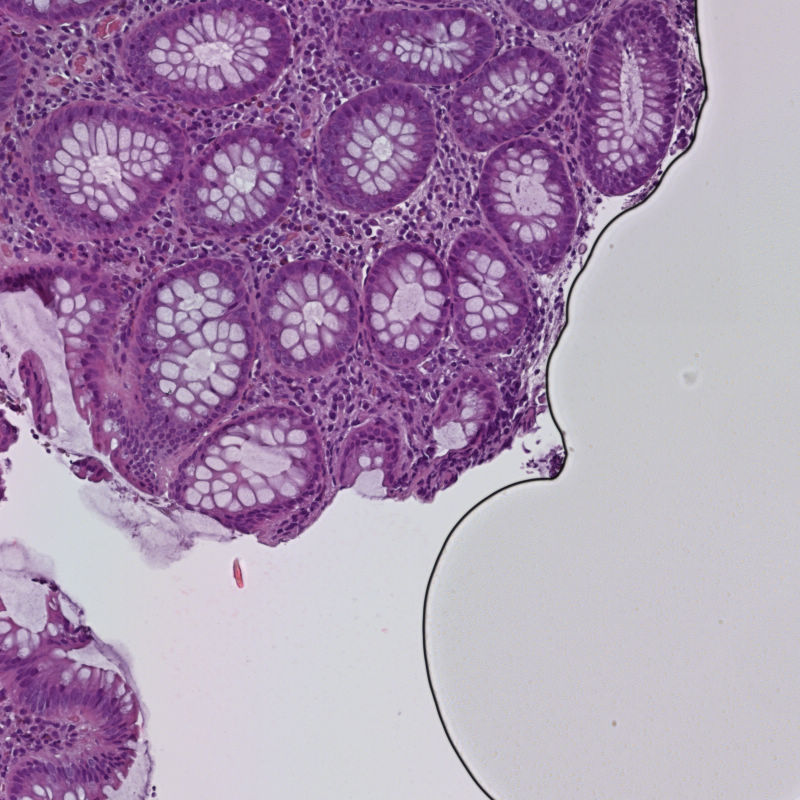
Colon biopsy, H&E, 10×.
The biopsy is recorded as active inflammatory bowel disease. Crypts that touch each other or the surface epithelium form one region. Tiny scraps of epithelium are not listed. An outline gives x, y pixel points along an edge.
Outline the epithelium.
(1, 29) (0, 133) (5, 121) (10, 115) (13, 98) (17, 93) (20, 83) (25, 74) (24, 67) (20, 61) (18, 50) (12, 43) (9, 35)
(0, 10) (22, 22) (57, 25) (87, 19) (114, 0) (0, 0)
(58, 110) (35, 130) (23, 159) (55, 229) (82, 241) (123, 235) (149, 219) (184, 168) (187, 145) (177, 126) (130, 106) (80, 102)
(289, 27) (257, 1) (210, 0) (146, 21) (124, 40) (119, 57) (142, 89) (179, 104) (219, 107) (275, 83) (291, 52)
(287, 141) (253, 125) (219, 137) (180, 188) (182, 221) (223, 238) (249, 237) (273, 223) (297, 186) (298, 164)
(352, 19) (340, 31) (343, 58) (358, 72) (400, 83) (360, 94) (322, 131) (317, 178) (328, 202) (374, 214) (409, 198) (437, 151) (431, 109) (410, 84) (463, 80) (449, 110) (455, 136) (471, 151) (498, 146) (477, 189) (485, 217) (522, 260) (545, 277) (554, 274) (573, 239) (576, 200) (562, 158) (544, 141) (521, 135) (563, 101) (568, 80) (560, 61) (528, 46) (486, 64) (496, 42) (493, 29) (466, 9) (392, 9)
(526, 24) (555, 33) (580, 23) (601, 0) (508, 0)
(651, 0) (628, 1) (593, 39) (578, 154) (592, 184) (609, 197) (628, 194) (654, 175) (676, 125) (679, 39)
(531, 311) (521, 270) (476, 230) (457, 239) (446, 265) (418, 244) (387, 250) (367, 275) (361, 305) (341, 270) (313, 259) (282, 267) (255, 314) (239, 259) (199, 259) (147, 290) (127, 368) (118, 375) (111, 347) (118, 316) (136, 288) (132, 277) (57, 261) (10, 262) (0, 242) (0, 297) (32, 292) (52, 313) (76, 411) (94, 447) (110, 460) (82, 455) (72, 472) (96, 484) (118, 476) (259, 539) (315, 496) (326, 471) (315, 423) (287, 406) (250, 412) (199, 440) (237, 404) (260, 347) (286, 372) (319, 374) (348, 352) (363, 325) (381, 361) (400, 369) (424, 360) (450, 323) (470, 352) (502, 352) (517, 342)
(29, 350) (21, 357) (18, 365) (19, 376) (23, 383) (25, 396) (31, 400) (32, 413) (37, 429) (48, 439) (52, 440) (60, 434) (63, 428) (55, 406) (53, 387) (46, 375) (40, 357) (34, 351)
(477, 370) (466, 371) (446, 389) (432, 419) (435, 429) (455, 426) (461, 434) (460, 444) (451, 448) (443, 458) (450, 465) (465, 462) (472, 449) (496, 429) (494, 417) (499, 403) (496, 387) (487, 374)
(0, 409) (0, 454) (7, 452) (17, 441) (19, 432) (6, 418) (5, 412)
(355, 429) (346, 439) (335, 463) (334, 476) (339, 486) (345, 489) (363, 474) (379, 473) (381, 483) (390, 495) (407, 494) (413, 473) (403, 463) (403, 436) (399, 427) (376, 419)
(0, 590) (4, 690) (33, 715) (82, 719) (87, 726) (72, 751) (28, 758) (16, 766) (7, 784) (8, 799) (108, 799) (128, 777) (139, 752) (138, 696) (117, 672) (73, 657) (89, 647) (94, 635) (63, 611) (56, 592) (48, 595) (44, 625) (33, 630) (8, 614)
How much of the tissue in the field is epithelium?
About 50%.